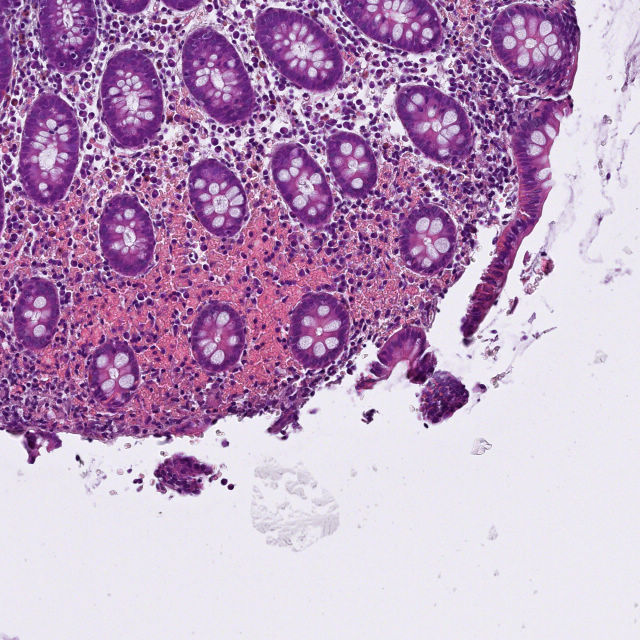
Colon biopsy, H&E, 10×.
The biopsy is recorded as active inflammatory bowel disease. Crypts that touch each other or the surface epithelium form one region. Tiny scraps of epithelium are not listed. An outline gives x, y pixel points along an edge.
Epithelium:
(0, 23) (0, 105) (9, 88) (13, 69) (10, 42)
(45, 94) (25, 122) (18, 172) (27, 195) (39, 205) (51, 206) (72, 182) (80, 160) (81, 134) (73, 109) (60, 97)
(40, 0) (39, 41) (46, 57) (61, 72) (79, 69) (97, 43) (94, 0)
(125, 50) (109, 61) (100, 98) (109, 130) (122, 146) (134, 149) (155, 137) (165, 117) (165, 106) (151, 61) (139, 51)
(107, 0) (109, 4) (116, 9) (127, 14) (135, 14) (144, 10) (151, 0)
(202, 27) (185, 42) (184, 83) (213, 118) (227, 125) (244, 121) (256, 104) (251, 79) (235, 48) (211, 27)
(255, 24) (256, 38) (267, 58) (285, 77) (318, 93) (329, 91) (338, 83) (344, 60) (339, 46) (323, 27) (307, 15) (286, 9) (269, 9)
(339, 0) (347, 17) (380, 43) (422, 55) (442, 41) (440, 18) (427, 0)
(405, 87) (396, 98) (395, 109) (415, 146) (429, 159) (448, 166) (464, 159) (471, 152) (473, 132) (462, 106) (431, 86)
(571, 5) (552, 9) (514, 5) (506, 9) (492, 27) (492, 48) (499, 61) (515, 76) (544, 87) (552, 98) (520, 125) (512, 140) (519, 176) (519, 201) (462, 321) (461, 330) (468, 337) (477, 331) (499, 298) (517, 252) (542, 216) (552, 188) (549, 155) (559, 135) (561, 120) (574, 110) (570, 91) (581, 46) (581, 31)
(118, 195) (106, 205) (99, 221) (100, 244) (113, 268) (133, 276) (152, 263) (156, 236) (144, 208) (134, 198)
(205, 159) (190, 173) (188, 195) (199, 223) (210, 233) (227, 238) (236, 234) (246, 220) (249, 198) (232, 171) (214, 159)
(282, 145) (271, 158) (272, 177) (281, 196) (303, 223) (311, 227) (325, 223) (335, 206) (326, 174) (301, 146)
(338, 133) (328, 141) (327, 162) (342, 191) (353, 198) (362, 198) (375, 186) (379, 175) (374, 152) (360, 136)
(422, 204) (408, 215) (400, 227) (398, 244) (400, 256) (410, 269) (431, 276) (452, 260) (458, 246) (457, 230) (441, 208)
(32, 278) (21, 290) (13, 310) (13, 322) (20, 343) (39, 351) (51, 343) (58, 328) (61, 310) (53, 284) (42, 278)
(121, 340) (105, 343) (91, 356) (88, 366) (88, 381) (93, 397) (112, 413) (130, 403) (141, 377) (138, 357)
(215, 301) (193, 322) (190, 345) (203, 369) (220, 373) (238, 362) (247, 343) (243, 316) (233, 306)
(327, 293) (306, 296) (290, 319) (289, 349) (301, 365) (315, 370) (341, 354) (351, 327) (347, 308)
(407, 327) (397, 333) (377, 354) (378, 359) (366, 369) (369, 374) (367, 376) (361, 374) (355, 388) (357, 390) (371, 388) (386, 379) (399, 361) (405, 361) (406, 377) (425, 386) (422, 392) (423, 413) (430, 421) (437, 424) (451, 417) (466, 403) (467, 392) (457, 379) (436, 370) (437, 360) (429, 349) (424, 332) (416, 327)
(54, 433) (40, 429) (34, 432) (28, 432) (25, 435) (26, 441) (24, 447) (28, 454) (29, 463) (35, 463) (36, 459) (40, 455) (41, 447) (44, 447) (49, 452) (60, 448) (63, 442)
(154, 472) (159, 481) (156, 488) (160, 492) (165, 493) (171, 489) (180, 495) (198, 495) (203, 487) (203, 478) (210, 475) (212, 470) (193, 457) (179, 452) (166, 459)
(221, 416) (212, 412) (195, 416) (171, 427) (167, 432) (169, 435) (180, 438) (184, 436) (198, 437) (209, 427) (215, 425)
(296, 403) (288, 407) (282, 403) (279, 406) (281, 410) (281, 415) (268, 429) (268, 431) (271, 434) (274, 435) (281, 434) (284, 440) (288, 438) (287, 434) (285, 433) (285, 427) (287, 425) (292, 425) (296, 427) (299, 423) (299, 407)
Epithelium makes up about 35% of the tissue, in 24 regions, 4 cut by the border.